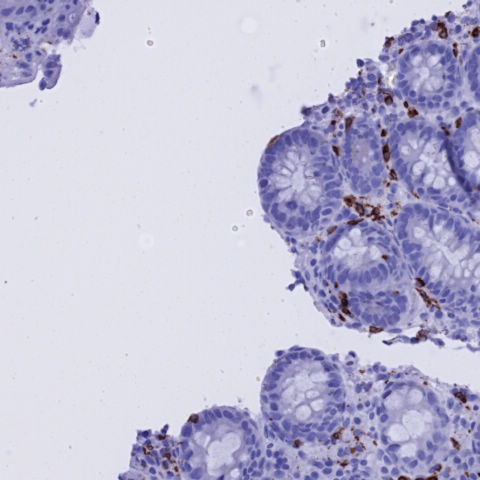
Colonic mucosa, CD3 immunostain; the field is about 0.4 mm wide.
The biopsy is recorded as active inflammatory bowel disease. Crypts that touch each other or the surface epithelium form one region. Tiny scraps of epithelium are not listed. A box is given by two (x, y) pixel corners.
Epithelium:
(0, 0)-(53, 19)
(256, 116)-(388, 238)
(319, 111)-(479, 331)
(393, 40)-(479, 113)
(259, 347)-(347, 448)
(375, 379)-(451, 472)
(178, 405)-(264, 479)
Epithelium makes up about 55% of the tissue, in 7 regions, 4 cut by the border.